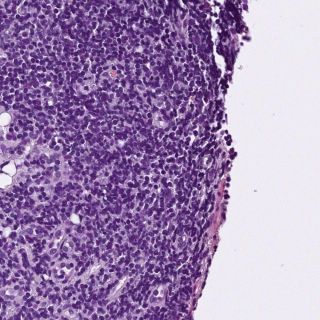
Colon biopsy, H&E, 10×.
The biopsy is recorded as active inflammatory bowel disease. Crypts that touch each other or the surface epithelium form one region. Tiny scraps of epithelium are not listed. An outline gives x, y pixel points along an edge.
There is no epithelium in this field.